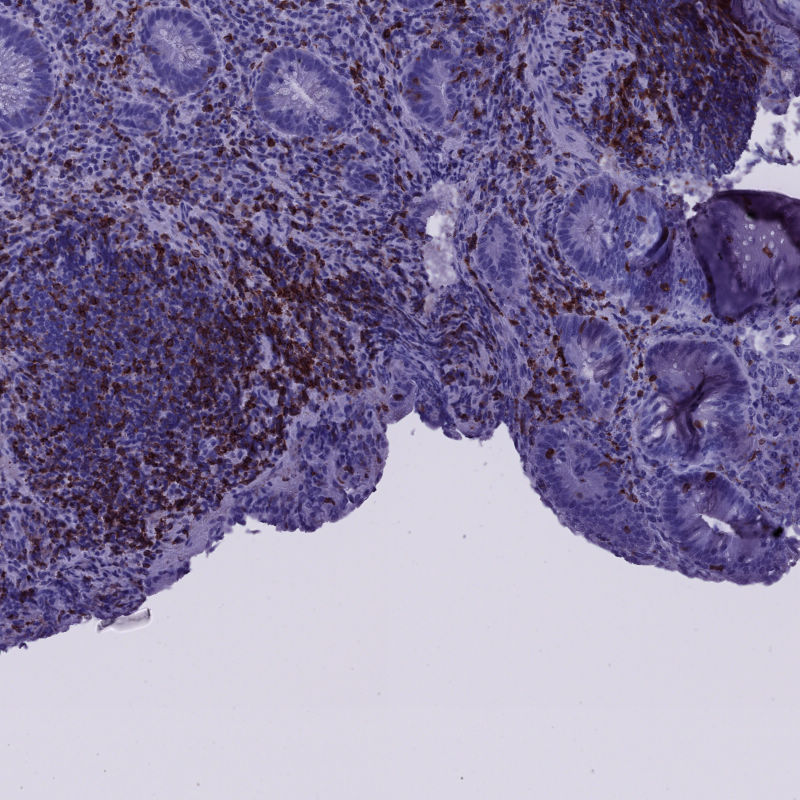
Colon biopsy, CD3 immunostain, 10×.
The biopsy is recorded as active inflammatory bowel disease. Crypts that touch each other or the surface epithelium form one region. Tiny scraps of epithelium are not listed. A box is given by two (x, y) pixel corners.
Epithelium makes up about 20% of the tissue, in 12 regions, 2 cut by the border.
Epithelium:
(0, 16)-(54, 134)
(108, 100)-(160, 131)
(139, 8)-(220, 95)
(255, 46)-(353, 138)
(403, 46)-(465, 140)
(343, 163)-(382, 193)
(476, 215)-(522, 294)
(557, 177)-(799, 315)
(551, 313)-(627, 416)
(636, 340)-(753, 462)
(533, 430)-(651, 552)
(662, 472)-(783, 584)